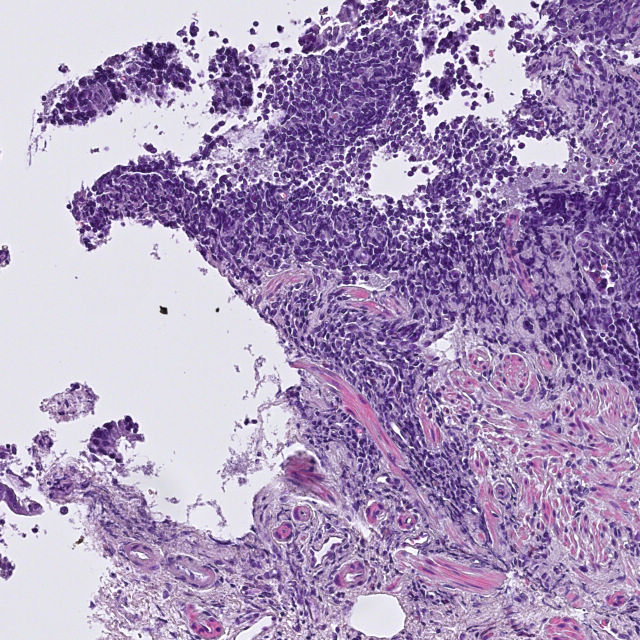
Colonic mucosa, H&E; the field is about 0.6 mm wide.
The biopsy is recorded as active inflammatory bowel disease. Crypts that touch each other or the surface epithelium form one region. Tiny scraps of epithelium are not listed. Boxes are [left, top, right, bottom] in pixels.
Epithelium:
[0, 481, 43, 516]
[87, 415, 142, 463]
Epithelium makes up under 5% of the tissue, in 2 regions, 1 cut by the border.